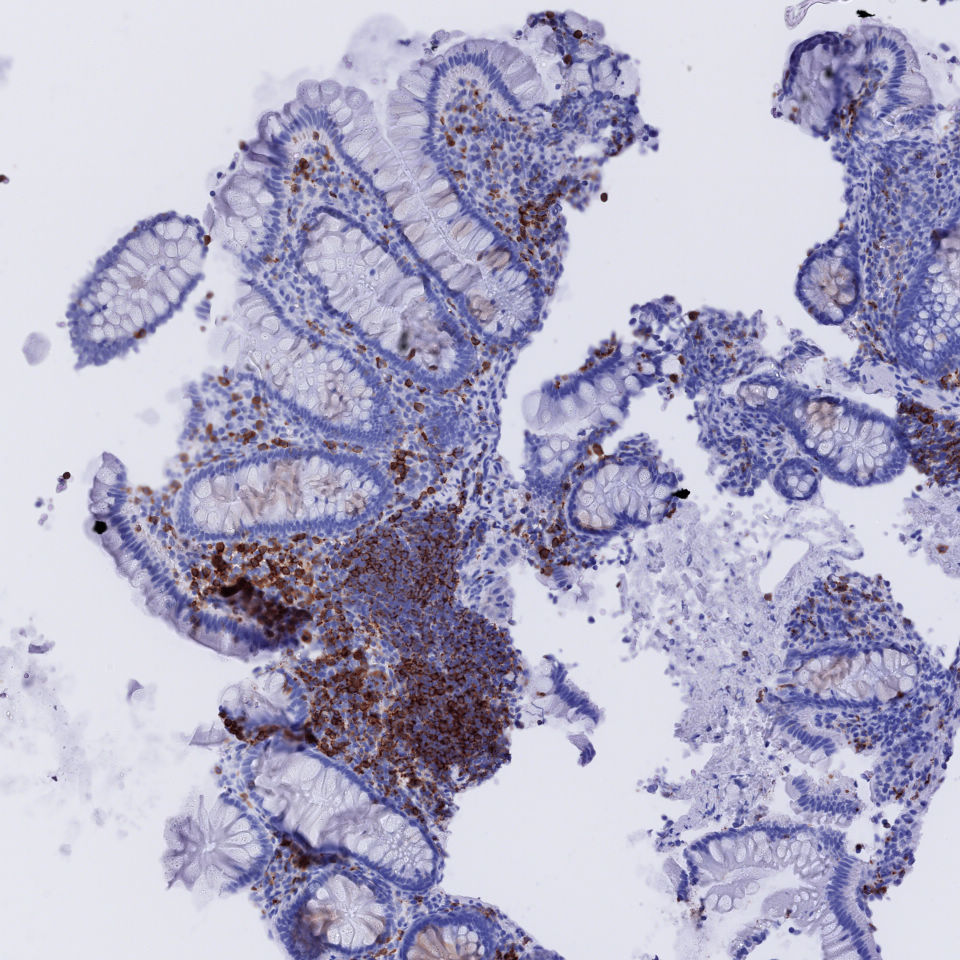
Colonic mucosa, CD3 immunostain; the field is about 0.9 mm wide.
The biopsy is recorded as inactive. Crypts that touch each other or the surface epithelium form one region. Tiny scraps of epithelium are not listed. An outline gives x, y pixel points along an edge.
Epithelium:
515,45 469,38 416,61 387,98 386,136 368,95 334,80 301,83 292,100 258,121 240,168 215,203 233,234 221,246 241,274 236,304 250,334 238,371 292,420 331,439 391,447 404,429 373,370 346,347 297,324 259,279 283,233 288,176 305,141 329,143 368,185 425,270 414,269 350,215 317,206 300,224 294,260 330,317 439,397 463,382 476,354 430,276 478,333 505,350 540,328 540,278 461,191 439,133 441,102 463,76 479,79 526,118 547,114 554,99 533,57
526,16 529,28 543,32 540,55 556,61 551,71 558,98 618,96 625,83 625,58 603,42 602,26 566,10 543,9
791,54 782,100 792,119 817,136 838,128 845,100 844,75 858,59 883,57 890,61 879,116 891,130 931,129 942,111 917,51 899,29 863,24 842,33 816,35
197,220 161,213 97,261 68,311 81,366 123,357 182,308 204,278 211,243
854,233 843,233 829,240 819,251 811,254 797,276 797,298 809,315 822,325 843,324 856,311 862,299 860,244
959,197 895,311 896,356 925,378 947,376 959,354
194,382 183,389 185,399 184,422 178,437 178,442 181,445 194,441 205,423 207,408 201,390
212,291 208,291 194,307 194,315 203,324 207,324 211,320 212,300 215,297 215,294
659,335 636,335 601,363 569,380 546,381 524,399 524,478 544,502 569,497 569,521 583,534 646,529 678,506 681,491 672,471 648,457 604,449 632,401 661,376 672,346
737,387 743,409 782,424 832,480 853,487 885,484 902,474 909,461 905,429 878,411 767,374
821,348 806,339 801,339 795,348 783,358 781,368 787,373 794,373 808,359 821,356
102,454 89,491 92,530 120,574 139,589 148,611 197,644 243,662 271,659 288,647 286,631 205,611 181,589 133,512 125,464 113,454
392,487 366,458 282,447 195,474 180,494 177,523 198,542 334,536 380,516
790,459 778,469 774,476 773,486 785,499 793,503 805,503 813,499 819,491 819,477 814,468 804,460
534,574 534,578 549,591 557,591 563,595 570,594 576,584 573,572 564,564 550,563
234,686 218,715 246,746 242,775 270,822 312,853 354,859 409,892 432,888 441,857 433,833 343,764 288,740 308,717 300,683 267,664 249,688
547,653 531,678 527,691 529,701 539,714 551,716 568,725 577,724 581,728 567,739 579,752 579,766 585,767 597,754 589,737 604,720 604,713 568,676 568,667 553,653
920,659 893,642 795,650 780,666 776,687 761,708 767,717 764,735 802,765 827,771 839,752 839,743 832,735 812,727 802,713 823,708 874,709 896,703 919,685
227,793 217,799 213,819 200,805 195,814 188,812 164,830 164,867 187,889 206,877 220,882 221,893 235,895 257,880 270,860 272,844 265,827
392,897 372,879 333,868 282,913 276,932 292,959 368,954 390,939 396,918
666,863 683,904 697,896 702,907 717,913 724,911 725,901 745,897 764,871 791,869 802,884 766,899 761,917 736,938 733,950 739,959 788,921 819,936 821,959 883,959 854,896 857,878 867,869 859,856 867,846 848,838 847,829 862,815 863,803 847,777 816,781 805,771 789,774 785,792 798,820 773,818 714,832 686,848 682,864 675,859
493,928 477,911 431,916 406,934 400,959 491,959
Epithelium makes up about 45% of the tissue, in 22 regions, 4 cut by the border.